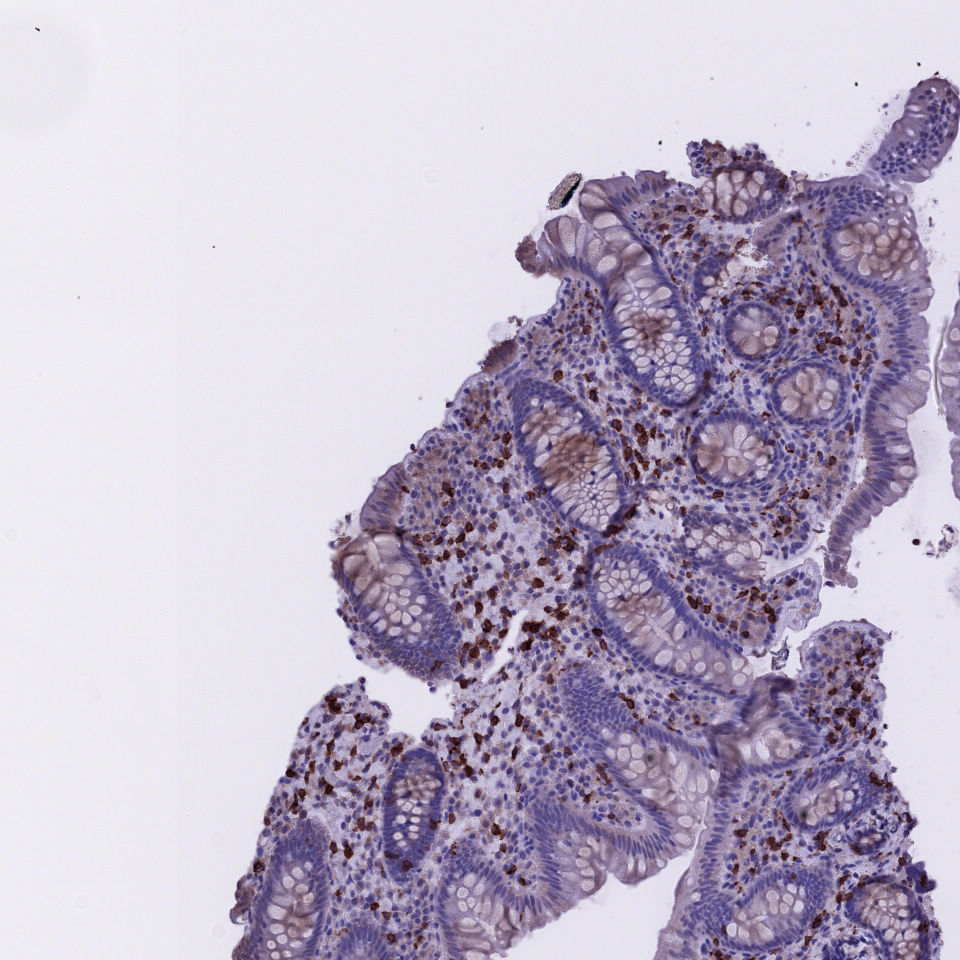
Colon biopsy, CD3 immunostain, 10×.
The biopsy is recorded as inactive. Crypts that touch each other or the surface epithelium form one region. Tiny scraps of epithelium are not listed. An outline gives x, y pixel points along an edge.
Epithelium makes up about 50% of the tissue, in 14 regions, 5 cut by the border.
Epithelium:
939,78 912,90 902,115 856,175 798,184 756,143 740,150 717,140 686,145 697,193 719,220 761,224 752,241 756,256 778,251 798,222 794,210 804,208 824,219 821,246 834,272 879,312 882,357 861,423 863,478 831,526 822,573 834,583 849,580 854,538 918,478 908,426 928,400 934,376 953,434 952,486 959,500 959,301 932,370 925,315 932,299 929,261 912,207 915,187 949,152 959,125 958,96
590,180 577,197 580,214 550,220 538,241 520,245 519,260 534,275 582,275 594,282 623,373 656,403 693,408 709,388 710,363 679,289 629,219 675,180 653,170
734,255 727,252 711,254 696,268 693,275 693,290 699,300 713,300 719,297 721,290 738,268 738,260
522,377 510,392 517,451 556,513 592,537 584,561 592,612 635,662 722,698 725,712 703,743 638,716 596,665 570,660 559,682 568,723 647,815 647,826 612,828 545,796 527,816 538,866 531,890 515,888 476,838 459,838 445,854 435,892 444,959 492,959 593,896 609,876 636,884 691,850 653,959 697,959 705,936 757,955 790,945 827,905 831,863 778,867 740,896 723,888 721,875 747,783 797,766 815,749 817,737 790,703 798,684 783,672 757,673 742,648 695,617 650,553 607,540 628,508 628,477 613,441 569,393
742,303 725,318 724,341 737,358 748,363 763,363 785,346 789,339 786,324 780,313 761,301
799,362 771,386 770,398 775,411 796,427 817,428 836,422 848,404 849,384 845,373 825,361
401,462 377,480 332,569 368,638 408,675 441,684 464,659 465,631 397,525 412,481
685,515 677,546 692,565 741,587 761,580 767,570 765,553 746,525 711,511 692,509
705,417 687,449 693,474 725,489 763,489 774,481 782,448 761,421 744,410 714,411
425,748 405,754 384,788 384,858 399,884 408,881 427,858 448,791 443,766
882,782 865,765 829,764 795,781 783,797 782,809 798,831 813,834 863,815 876,804
318,822 299,824 276,845 252,910 257,889 244,875 237,882 230,917 235,923 246,913 249,928 234,959 315,958 330,905 330,836
864,877 845,901 848,917 878,940 885,959 931,959 929,922 907,884 892,875
331,959 396,959 393,948 384,932 375,923 366,919 355,922 343,932